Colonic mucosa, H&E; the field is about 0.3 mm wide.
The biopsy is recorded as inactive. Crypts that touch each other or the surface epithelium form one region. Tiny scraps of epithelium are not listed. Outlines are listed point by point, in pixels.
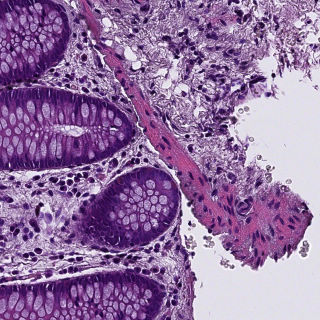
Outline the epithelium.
(0, 91) (0, 173) (91, 165) (134, 141) (132, 120) (103, 98) (52, 87)
(0, 0) (0, 86) (43, 75) (63, 58) (72, 28) (65, 9) (53, 0)
(171, 174) (160, 167) (142, 167) (116, 179) (75, 225) (80, 243) (124, 250) (147, 245) (164, 234) (182, 199)
(165, 295) (131, 270) (3, 285) (0, 319) (155, 319)
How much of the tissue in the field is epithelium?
About 30%.